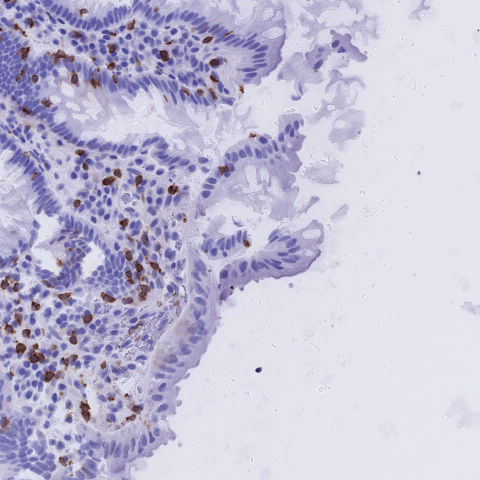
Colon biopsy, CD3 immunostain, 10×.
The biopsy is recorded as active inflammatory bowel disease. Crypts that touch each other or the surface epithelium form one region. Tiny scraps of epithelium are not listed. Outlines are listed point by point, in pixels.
Epithelium:
(283, 0) (35, 0) (86, 31) (133, 18) (185, 25) (232, 59) (229, 95) (191, 90) (151, 74) (110, 72) (58, 51) (37, 52) (0, 24) (0, 96) (71, 147) (124, 159) (148, 156) (194, 176) (197, 185) (188, 216) (188, 307) (151, 362) (143, 418) (117, 432) (92, 432) (75, 452) (78, 468) (58, 475) (45, 433) (33, 416) (14, 407) (0, 367) (3, 479) (134, 479) (140, 461) (176, 440) (168, 418) (182, 405) (179, 384) (200, 365) (235, 292) (252, 282) (303, 274) (322, 256) (324, 225) (316, 219) (295, 225) (313, 206) (310, 200) (296, 204) (304, 116) (286, 112) (274, 135) (247, 125) (249, 112) (239, 112) (247, 86) (259, 86) (276, 72) (277, 80) (294, 81) (290, 98) (298, 101) (307, 82) (323, 80) (320, 70) (332, 54) (357, 61) (366, 56) (352, 31) (334, 30) (328, 43) (286, 60) (293, 17); excluding (227, 200) (240, 203) (259, 214) (263, 214) (264, 211) (267, 210) (267, 217) (279, 223) (268, 234) (265, 245) (251, 255) (246, 253) (252, 247) (252, 238) (243, 222) (238, 219) (232, 219) (231, 223) (236, 228) (232, 233) (227, 234) (222, 231) (226, 224) (226, 217) (224, 215) (216, 217) (210, 216) (212, 210); excluding (179, 130) (170, 137) (164, 136) (159, 132) (147, 132) (144, 134) (130, 132) (123, 139) (117, 141) (108, 140) (97, 133) (98, 131) (103, 131) (109, 120) (116, 114) (123, 116) (133, 115) (134, 110) (130, 103) (138, 96) (146, 96) (152, 99) (154, 93) (161, 99) (166, 122) (173, 127) (177, 127)
(0, 128) (0, 158) (14, 178) (0, 194) (10, 220) (0, 221) (0, 269) (32, 271) (50, 288) (79, 286) (107, 302) (130, 294) (142, 276) (133, 254) (67, 210) (36, 160)
Epithelium makes up about 55% of the tissue, in 2 regions, 2 cut by the border.